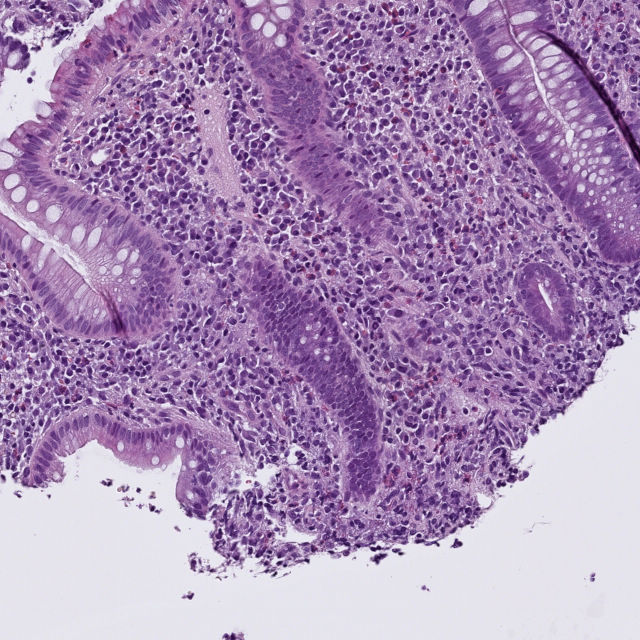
Colon biopsy, H&E, 10×.
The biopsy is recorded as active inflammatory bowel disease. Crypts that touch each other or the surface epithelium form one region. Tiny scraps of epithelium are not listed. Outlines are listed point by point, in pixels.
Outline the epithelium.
1,26 0,90 2,83 5,80 6,69 22,71 27,68 31,60 28,47 18,39 9,35
193,0 123,1 63,59 49,89 51,99 39,104 35,118 0,146 0,154 11,159 9,166 0,166 3,202 88,266 106,270 103,280 87,281 0,210 0,259 17,267 62,330 79,337 146,338 166,330 175,314 177,272 164,244 114,203 56,176 52,159 62,133 119,57 165,28
230,0 238,17 245,59 265,89 271,113 287,134 289,154 299,176 351,229 368,234 381,228 385,222 383,213 350,178 336,156 334,144 326,137 322,124 323,81 318,70 299,52 299,31 308,6 325,8 367,0
438,0 458,15 501,113 609,261 639,261 639,112 612,120 550,0
246,258 241,278 258,336 315,391 338,423 345,447 344,493 366,503 376,493 383,469 379,410 361,364 324,303 296,288 271,260
526,266 516,280 518,300 552,340 567,341 576,328 573,291 556,271 542,263
20,478 22,486 34,489 61,483 66,476 63,459 94,440 120,460 146,470 168,466 179,457 175,496 187,517 205,521 225,446 219,434 189,422 135,427 90,409 55,424
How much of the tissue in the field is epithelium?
About 30%.